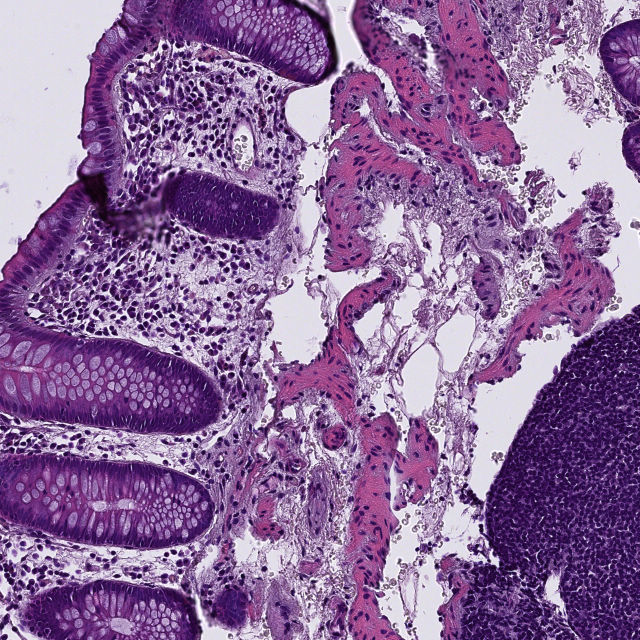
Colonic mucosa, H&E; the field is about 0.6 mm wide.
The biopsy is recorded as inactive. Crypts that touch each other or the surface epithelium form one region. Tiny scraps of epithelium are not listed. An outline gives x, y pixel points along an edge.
Epithelium:
297,0 124,1 89,59 79,131 86,154 76,180 39,217 2,270 0,411 27,421 146,436 190,435 218,420 222,397 194,364 132,340 83,339 29,321 28,300 72,245 89,208 118,187 124,146 116,81 130,61 157,42 164,22 184,41 242,55 282,77 315,86 337,71 340,58 328,20
612,28 600,43 599,54 616,90 639,107 639,19
638,122 630,126 624,132 622,138 622,152 629,167 639,175
162,189 161,200 171,216 216,239 258,240 273,230 280,217 271,196 206,172 182,172
0,457 0,516 60,539 156,551 195,541 215,516 199,481 150,462
21,618 40,639 198,639 194,604 178,591 105,579 48,590
230,586 216,597 212,606 212,615 215,621 223,627 237,631 248,623 249,597 243,589
Epithelium makes up about 20% of the tissue, in 7 regions, 5 cut by the border.